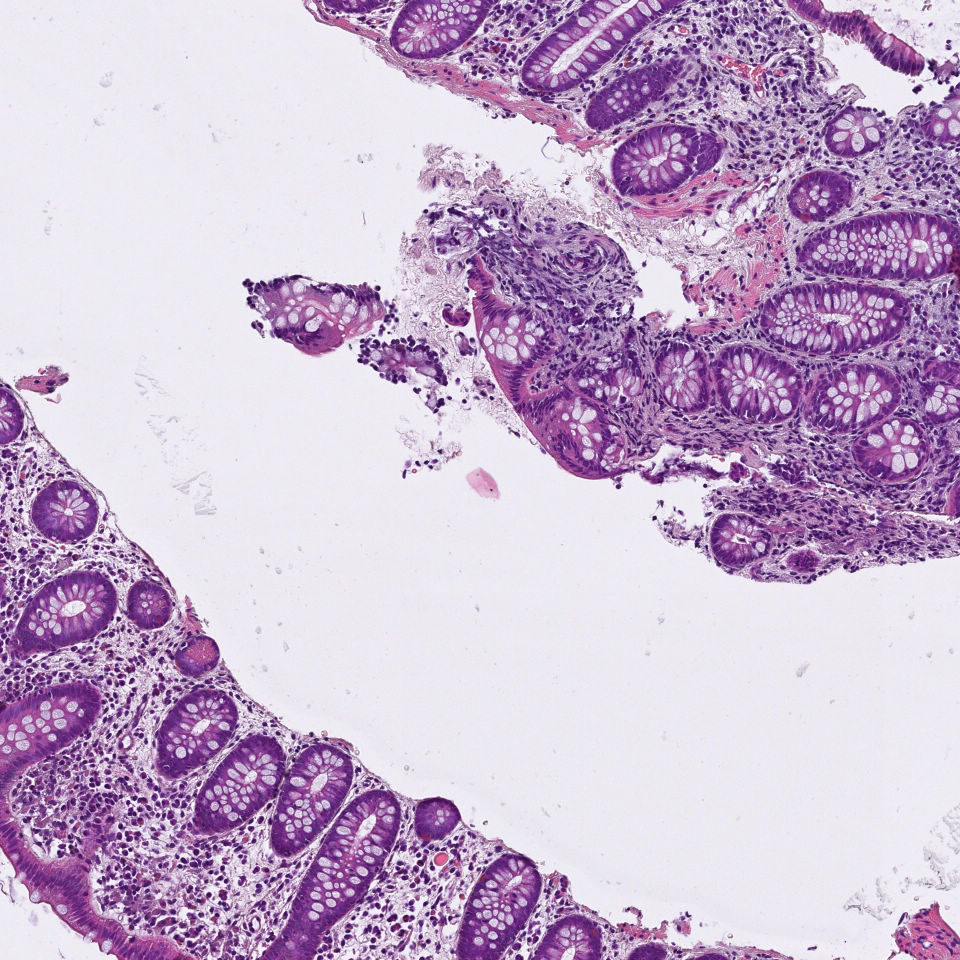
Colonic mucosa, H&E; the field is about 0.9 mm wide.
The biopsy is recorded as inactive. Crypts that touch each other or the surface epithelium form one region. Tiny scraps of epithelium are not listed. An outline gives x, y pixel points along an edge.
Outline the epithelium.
323,0 325,4 339,12 351,15 369,13 393,0
390,43 405,58 438,59 467,41 500,0 411,0 393,25
690,0 639,0 613,19 609,18 613,11 631,0 589,0 531,53 521,77 541,94 570,91 598,73 645,28; excluding 600,31 599,34 583,49 581,53 564,70 556,74 552,72 551,70 554,64 565,51 572,47 580,40 588,37 593,31 595,30
685,61 674,57 620,77 593,98 587,123 604,131 637,116 684,76
721,142 705,131 675,123 644,129 616,150 611,162 614,184 623,195 638,200 668,194 694,173 712,168 721,158
785,0 804,19 845,40 862,44 881,64 896,72 914,77 926,68 939,85 949,85 953,77 959,76 958,61 947,60 940,65 936,60 926,58 859,10 828,10 822,0
871,108 849,106 826,124 825,144 833,154 854,159 883,145 886,126
959,82 951,87 941,102 932,103 918,121 922,134 940,145 959,143
850,184 828,170 810,172 797,181 787,197 789,210 805,223 819,223 834,217 850,201
959,226 927,212 871,214 813,234 797,261 825,276 927,282 959,268
242,283 246,305 277,337 311,356 370,331 386,313 380,293 366,285 314,284 300,275
358,341 356,361 368,365 382,379 393,383 407,379 407,370 413,368 437,383 446,383 444,368 437,355 426,344 418,344 411,336 388,343 370,336
446,303 442,311 442,315 444,319 448,323 457,327 465,326 468,323 471,314 462,305 454,313 452,313 450,311 452,306 449,303
468,258 473,266 468,285 476,291 476,336 515,413 566,471 589,480 628,472 627,444 614,428 611,411 638,395 643,384 636,330 626,331 617,350 583,358 562,385 536,392 531,377 557,342 551,324 530,307 505,303 480,260
654,361 660,395 674,411 696,414 705,410 714,384 721,404 731,415 771,425 790,418 803,395 802,376 790,363 748,344 725,348 709,365 701,350 672,342 662,348
912,310 900,293 886,287 805,283 773,295 760,309 760,325 774,344 817,357 836,357 894,339
821,374 806,411 814,426 835,435 857,433 853,455 874,478 893,483 921,471 931,444 917,422 892,416 903,391 891,372 857,362
954,361 935,365 918,390 919,409 930,422 939,426 959,418 959,365
0,386 0,446 16,439 21,433 25,415 14,395
58,480 37,497 32,505 32,520 47,538 64,544 75,543 94,531 100,511 91,493 73,480
769,465 769,470 785,484 815,489 820,486 815,479 806,473 802,465 797,461 784,460 781,462 773,462
114,586 97,571 75,571 53,580 27,606 12,648 26,656 95,637 106,629 117,609
142,580 129,591 127,616 141,629 156,629 171,618 172,600 162,586
188,633 179,645 174,659 183,674 199,678 218,665 221,653 218,644 211,637 202,633
713,525 710,534 712,552 730,567 742,568 764,559 776,541 769,526 751,515 722,515
820,560 813,550 798,550 792,552 787,557 785,567 793,573 805,574 814,571 818,567
2,705 0,848 30,898 49,905 71,929 117,959 194,959 165,940 129,933 101,915 94,905 89,857 76,853 59,860 41,859 11,812 11,789 20,775 95,722 101,706 97,690 83,682 54,685 15,704
224,692 193,691 169,712 157,735 156,768 161,775 171,780 207,764 224,749 239,723 238,708
255,734 205,782 194,822 203,833 223,833 278,796 270,844 277,855 289,858 336,819 298,888 289,921 259,959 314,959 323,935 361,902 384,866 403,810 393,793 381,789 365,792 342,809 354,780 347,754 317,743 288,769 280,744
432,797 421,801 415,809 415,831 423,839 438,841 456,828 462,816 453,802 441,797
533,860 513,852 484,872 465,905 457,959 501,959 542,892 543,879
602,935 588,918 566,916 548,929 532,959 562,959 571,948 574,949 571,959 601,959
666,952 661,946 649,943 638,947 628,959 664,959
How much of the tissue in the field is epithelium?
About 40%.